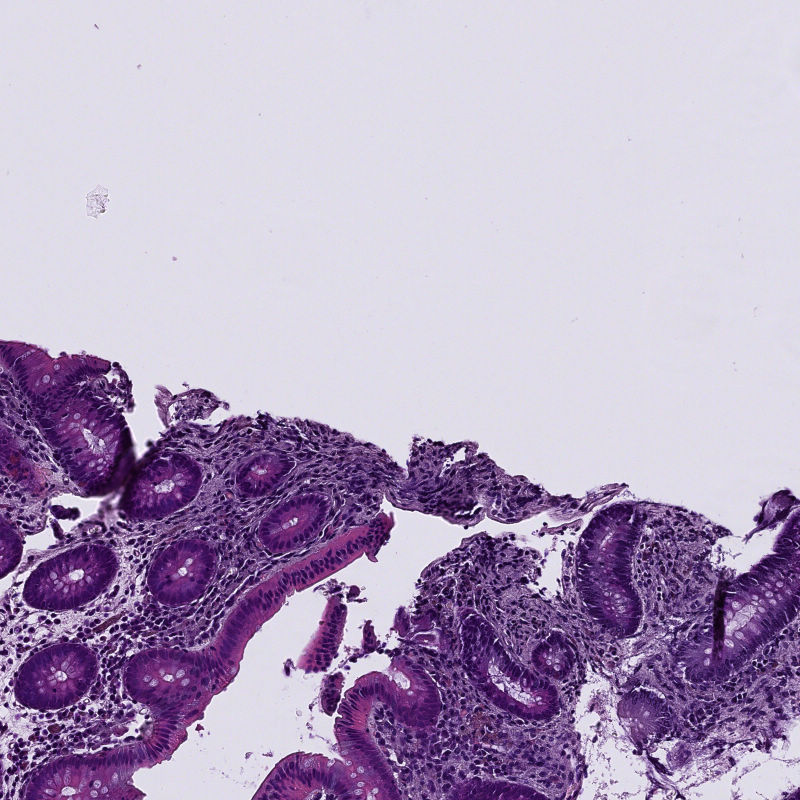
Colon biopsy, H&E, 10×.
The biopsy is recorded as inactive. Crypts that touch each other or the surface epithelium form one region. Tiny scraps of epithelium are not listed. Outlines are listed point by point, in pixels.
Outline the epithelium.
(0, 340) (0, 367) (29, 401) (56, 460) (89, 496) (121, 493) (122, 509) (141, 522) (166, 517) (195, 498) (200, 466) (181, 453) (137, 461) (124, 417) (86, 383) (107, 374) (109, 362) (85, 354) (52, 357) (32, 344)
(0, 424) (0, 468) (16, 482) (31, 488) (38, 479) (36, 469) (13, 435)
(290, 458) (281, 452) (260, 453) (236, 470) (237, 486) (250, 497) (268, 494) (286, 480) (293, 467)
(330, 502) (318, 494) (305, 494) (281, 503) (261, 522) (262, 543) (278, 554) (304, 547) (327, 523)
(636, 502) (602, 509) (577, 546) (574, 582) (580, 601) (599, 626) (621, 640) (634, 634) (643, 614) (633, 584) (633, 558) (646, 516)
(791, 489) (762, 500) (753, 517) (754, 535) (781, 528) (772, 552) (722, 584) (713, 615) (677, 647) (673, 658) (692, 683) (736, 672) (798, 615) (799, 498)
(0, 514) (0, 580) (14, 571) (23, 554) (19, 535)
(116, 555) (103, 544) (68, 550) (44, 562) (30, 575) (24, 586) (24, 599) (42, 611) (62, 613) (77, 609) (111, 585) (120, 566)
(392, 520) (381, 515) (258, 584) (211, 645) (199, 651) (155, 648) (133, 656) (124, 685) (150, 712) (150, 731) (130, 745) (51, 762) (32, 777) (25, 799) (143, 799) (134, 774) (169, 759) (187, 739) (188, 728) (233, 681) (253, 636) (296, 593) (363, 556) (376, 561) (391, 537)
(205, 542) (182, 539) (157, 556) (147, 583) (161, 602) (177, 607) (205, 592) (217, 564) (214, 550)
(341, 595) (330, 599) (320, 627) (299, 663) (308, 674) (326, 673) (338, 656) (348, 614)
(368, 621) (363, 630) (362, 651) (365, 654) (380, 652) (382, 649) (376, 637) (374, 627)
(398, 610) (392, 628) (398, 634) (398, 640) (401, 643) (432, 648) (440, 652) (447, 650) (447, 641) (440, 619) (433, 610) (426, 610) (415, 615) (408, 613) (403, 607)
(465, 617) (459, 637) (466, 672) (473, 685) (494, 705) (531, 722) (550, 720) (561, 703) (554, 682) (568, 676) (576, 662) (571, 643) (561, 634) (553, 634) (535, 647) (531, 655) (533, 667) (529, 668) (510, 655) (500, 635) (478, 615)
(95, 657) (76, 642) (60, 642) (48, 647) (20, 669) (15, 684) (17, 699) (38, 710) (55, 710) (74, 704) (87, 693) (99, 666)
(425, 669) (416, 661) (402, 656) (396, 658) (385, 673) (375, 671) (363, 675) (347, 691) (343, 690) (345, 680) (341, 674) (328, 674) (323, 680) (320, 698) (325, 712) (335, 717) (334, 734) (339, 756) (329, 758) (316, 753) (293, 753) (274, 767) (252, 799) (305, 799) (314, 792) (325, 792) (334, 799) (402, 799) (396, 781) (370, 735) (369, 716) (376, 706) (383, 706) (413, 729) (423, 730) (432, 726) (439, 716) (441, 702) (438, 690)
(627, 679) (614, 688) (617, 714) (627, 738) (639, 749) (653, 752) (672, 730) (676, 714) (655, 688)
(457, 790) (457, 799) (549, 799) (531, 787) (475, 778)
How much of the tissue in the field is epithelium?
About 40%.